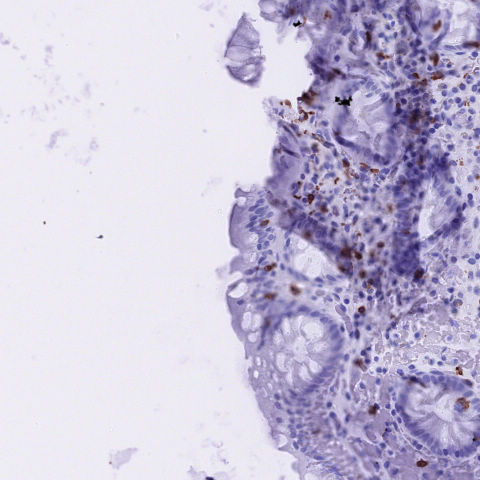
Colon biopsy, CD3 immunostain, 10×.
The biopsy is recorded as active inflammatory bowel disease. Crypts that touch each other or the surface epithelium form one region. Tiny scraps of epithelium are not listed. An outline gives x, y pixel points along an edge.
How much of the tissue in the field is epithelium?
About 45%.
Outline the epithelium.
242,13 225,40 224,59 228,61 224,68 234,81 254,88 259,86 266,57 252,24 254,20
278,120 270,175 261,186 238,190 229,214 238,252 230,272 241,276 229,285 226,304 250,360 248,380 266,433 295,458 291,469 299,479 365,479 332,436 321,402 345,351 342,328 324,310 288,301 279,285 288,275 327,287 349,277 352,264 319,220 289,204 300,143; excluding 310,246 321,252 326,258 326,261 321,265 321,273 314,278 308,276 305,270 297,269 295,265 295,258 304,253
260,0 260,13 276,25 277,38 282,40 295,28 297,40 310,42 306,53 310,74 316,79 326,77 349,33 345,0
348,58 333,115 333,135 356,158 387,165 399,147 401,109 389,85 368,63
404,0 407,24 431,52 457,53 479,46 479,0
437,148 426,149 406,164 393,189 398,243 414,250 453,239 466,220 465,207 452,188 450,166
409,377 396,403 405,428 439,457 464,458 478,450 479,393 471,382 441,372